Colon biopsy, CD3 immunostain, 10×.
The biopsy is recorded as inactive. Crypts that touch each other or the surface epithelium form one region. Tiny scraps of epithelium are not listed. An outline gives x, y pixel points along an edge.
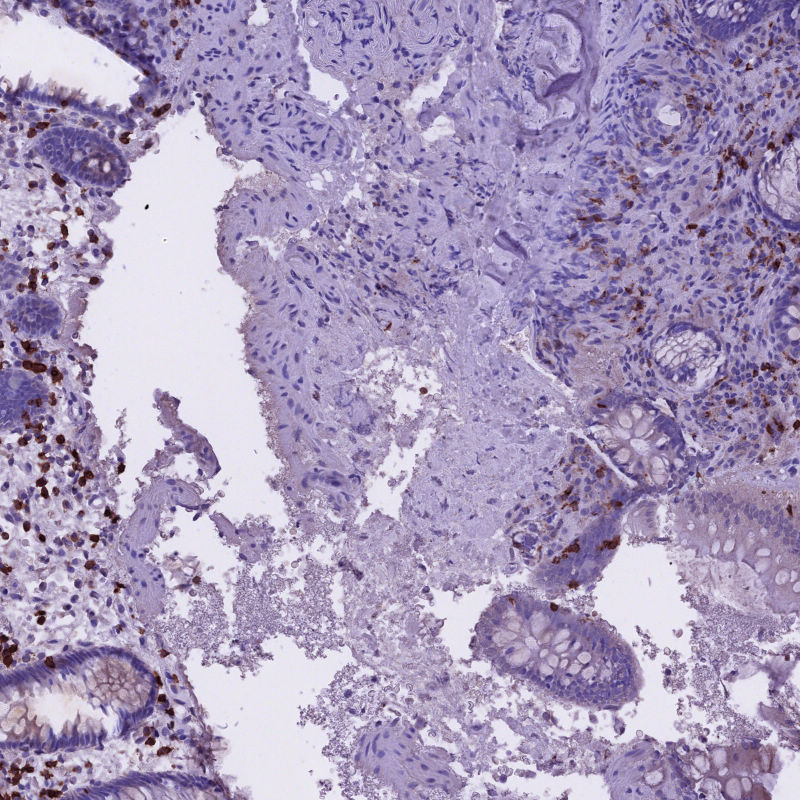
Epithelium:
(25, 0) (49, 4) (64, 12) (86, 6) (97, 7) (115, 14) (122, 24) (131, 63) (139, 72) (137, 76) (138, 89) (129, 97) (130, 105) (123, 110) (118, 103) (107, 105) (98, 98) (89, 102) (87, 94) (81, 89) (70, 89) (54, 81) (41, 85) (26, 75) (21, 77) (17, 85) (14, 86) (10, 80) (2, 76) (0, 78) (0, 97) (7, 102) (22, 100) (74, 109) (102, 119) (112, 120) (130, 130) (137, 129) (139, 127) (137, 121) (150, 110) (159, 86) (158, 72) (148, 56) (142, 20) (133, 1)
(34, 139) (33, 152) (59, 174) (102, 188) (118, 188) (125, 183) (130, 164) (111, 141) (97, 132) (56, 126)
(657, 94) (647, 103) (645, 109) (647, 127) (654, 134) (673, 135) (678, 133) (688, 120) (685, 107) (668, 93)
(685, 0) (695, 28) (713, 43) (734, 43) (776, 11) (787, 33) (799, 40) (799, 0)
(799, 117) (772, 149) (773, 156) (757, 165) (751, 175) (754, 198) (761, 208) (784, 227) (799, 232) (799, 152) (795, 142) (799, 140)
(0, 251) (1, 291) (12, 287) (25, 274) (25, 266) (21, 260)
(43, 381) (21, 370) (0, 370) (0, 433) (49, 410) (52, 397)
(7, 311) (8, 324) (15, 333) (24, 337) (52, 338) (63, 324) (61, 305) (54, 298) (44, 295) (20, 297)
(693, 315) (669, 322) (647, 345) (647, 356) (656, 370) (678, 390) (696, 384) (698, 374) (715, 363) (722, 350) (717, 333)
(799, 278) (779, 297) (772, 313) (772, 323) (778, 339) (790, 353) (798, 358)
(592, 402) (580, 419) (582, 430) (626, 478) (614, 483) (611, 512) (586, 527) (535, 584) (564, 590) (586, 583) (613, 558) (624, 535) (659, 542) (658, 509) (666, 497) (674, 546) (696, 558) (748, 566) (768, 607) (799, 620) (799, 473) (781, 484) (737, 471) (700, 479) (681, 427) (661, 408) (624, 389)
(481, 615) (486, 658) (548, 699) (601, 708) (632, 699) (642, 686) (632, 648) (601, 621) (522, 593) (500, 597)
(159, 677) (133, 652) (114, 646) (74, 649) (65, 645) (51, 658) (2, 673) (0, 751) (91, 751) (109, 741) (99, 720) (79, 715) (56, 735) (49, 724) (32, 714) (29, 700) (35, 683) (42, 689) (76, 694) (95, 708) (111, 706) (119, 717) (117, 730) (122, 737) (151, 715) (160, 690)
(665, 754) (671, 787) (680, 799) (770, 799) (766, 779) (774, 754) (766, 746) (730, 743) (702, 749) (681, 740)
(234, 799) (222, 779) (180, 770) (134, 772) (79, 787) (61, 799)
Epithelium makes up about 15% of the tissue, in 15 regions, 10 cut by the border.